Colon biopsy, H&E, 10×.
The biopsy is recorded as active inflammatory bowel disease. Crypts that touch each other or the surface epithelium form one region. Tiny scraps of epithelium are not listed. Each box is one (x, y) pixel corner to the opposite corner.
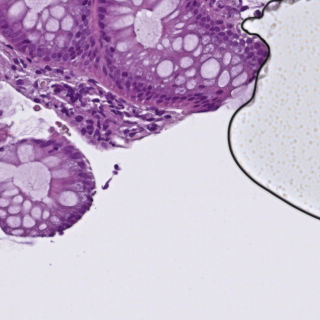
Epithelium:
(0, 0) to (271, 114)
(0, 133) to (96, 239)
Epithelium makes up about 60% of the tissue, in 2 regions, 2 cut by the border.